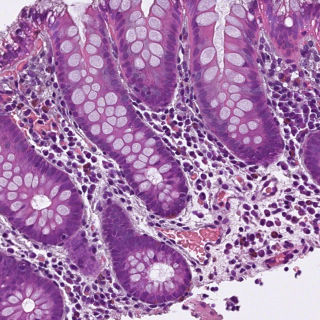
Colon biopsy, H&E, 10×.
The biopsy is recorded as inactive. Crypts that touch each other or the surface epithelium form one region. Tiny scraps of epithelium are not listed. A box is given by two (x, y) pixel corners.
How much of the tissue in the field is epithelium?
About 55%.
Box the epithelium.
(0, 105)-(98, 274)
(0, 0)-(319, 219)
(0, 250)-(65, 319)
(101, 202)-(193, 306)
(303, 132)-(319, 185)